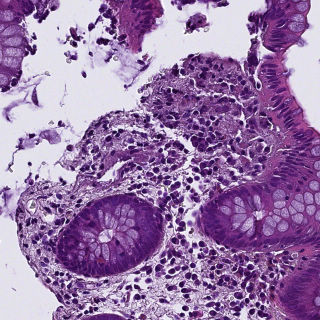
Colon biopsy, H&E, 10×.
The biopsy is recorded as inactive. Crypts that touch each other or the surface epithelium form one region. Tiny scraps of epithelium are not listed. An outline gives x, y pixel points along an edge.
Epithelium:
52,0 0,0 0,93 17,85 30,46 26,18
159,0 119,2 119,25 132,48 141,48 145,38 161,17 163,8
264,0 265,10 248,17 248,29 262,32 259,101 279,130 276,152 257,181 210,200 201,227 237,250 296,249 301,260 279,300 292,319 319,319 319,132 295,96 286,65 290,48 308,28 311,0
163,217 154,206 132,194 99,198 87,205 61,234 56,257 63,267 82,276 100,278 122,274 157,251 165,233
Epithelium makes up about 35% of the tissue, in 4 regions, 3 cut by the border.